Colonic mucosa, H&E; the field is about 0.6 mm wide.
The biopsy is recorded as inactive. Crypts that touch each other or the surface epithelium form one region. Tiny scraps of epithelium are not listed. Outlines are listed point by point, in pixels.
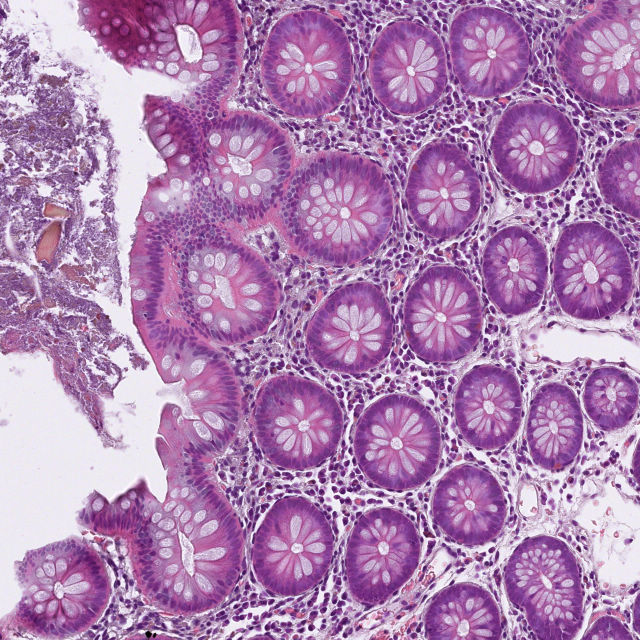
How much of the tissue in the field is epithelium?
About 55%.
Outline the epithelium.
79,0 83,25 117,62 187,76 180,99 150,96 144,106 165,171 136,218 129,283 137,333 163,381 182,385 191,415 174,403 160,415 162,501 144,483 111,501 95,492 77,521 124,543 150,602 190,616 224,600 244,561 245,537 215,472 242,424 241,389 209,343 263,334 280,298 275,275 240,235 273,227 316,263 354,264 387,238 394,199 370,160 298,155 269,119 231,107 244,48 232,0; excluding 178,26 185,27 192,35 197,36 202,51 201,58 199,60 188,62 185,59 178,41 176,30
300,11 288,14 273,28 262,57 262,78 282,110 312,119 342,102 354,62 340,27 322,13
400,21 387,28 375,44 370,80 380,100 392,111 412,115 434,105 443,94 448,81 447,59 439,38 430,29 416,22
478,6 463,12 453,22 451,56 462,89 478,98 491,98 515,88 527,74 533,56 528,37 513,16 500,9
527,102 505,113 491,146 504,177 521,191 539,194 558,187 570,176 579,158 579,139 569,120 556,108
596,0 593,11 564,38 557,55 560,75 593,104 639,106 639,0
438,142 425,148 417,157 405,197 408,210 419,228 432,237 446,240 458,236 473,223 480,209 482,189 478,174 467,157 455,146
511,226 488,242 482,256 482,272 493,303 505,314 519,316 541,301 548,281 549,260 545,247 533,234 520,226
578,222 557,243 553,290 565,312 593,322 612,316 627,303 634,279 620,241 593,222
632,141 608,154 598,171 598,182 607,201 639,219 639,141
272,379 261,390 253,413 262,451 275,464 291,470 318,466 336,452 342,437 344,419 333,395 306,379
371,283 354,282 340,288 318,310 307,345 321,365 353,374 379,364 389,353 396,325 386,297
435,266 410,289 403,308 403,327 419,357 431,363 447,363 464,358 476,347 482,333 483,312 478,293 465,275 453,267
481,365 461,381 454,398 454,414 467,441 477,448 490,450 514,438 522,421 524,403 512,372
549,383 531,401 526,438 535,462 555,471 569,466 581,450 585,425 577,397 567,387
602,367 588,378 584,404 595,424 614,431 625,427 639,405 639,389 623,370
301,497 276,503 254,537 252,559 258,579 284,597 314,587 334,558 335,538 325,514
399,510 378,508 370,511 356,523 348,540 345,556 348,586 361,603 374,605 388,599 413,575 422,552 420,537 411,521
393,394 366,412 358,423 354,445 358,461 370,479 384,488 405,491 423,484 435,472 442,437 437,420 425,405 405,394
461,466 439,483 432,501 432,515 455,541 480,546 500,532 508,504 499,483 490,473 477,467
84,538 69,537 25,556 16,572 23,596 12,619 15,626 64,639 100,616 111,584 103,561
427,609 428,639 502,639 499,609 491,595 478,585 453,585 441,591
530,537 504,569 507,595 524,611 538,638 574,639 585,618 578,562 562,541 548,535
583,637 583,639 633,639 620,621 610,616 598,620